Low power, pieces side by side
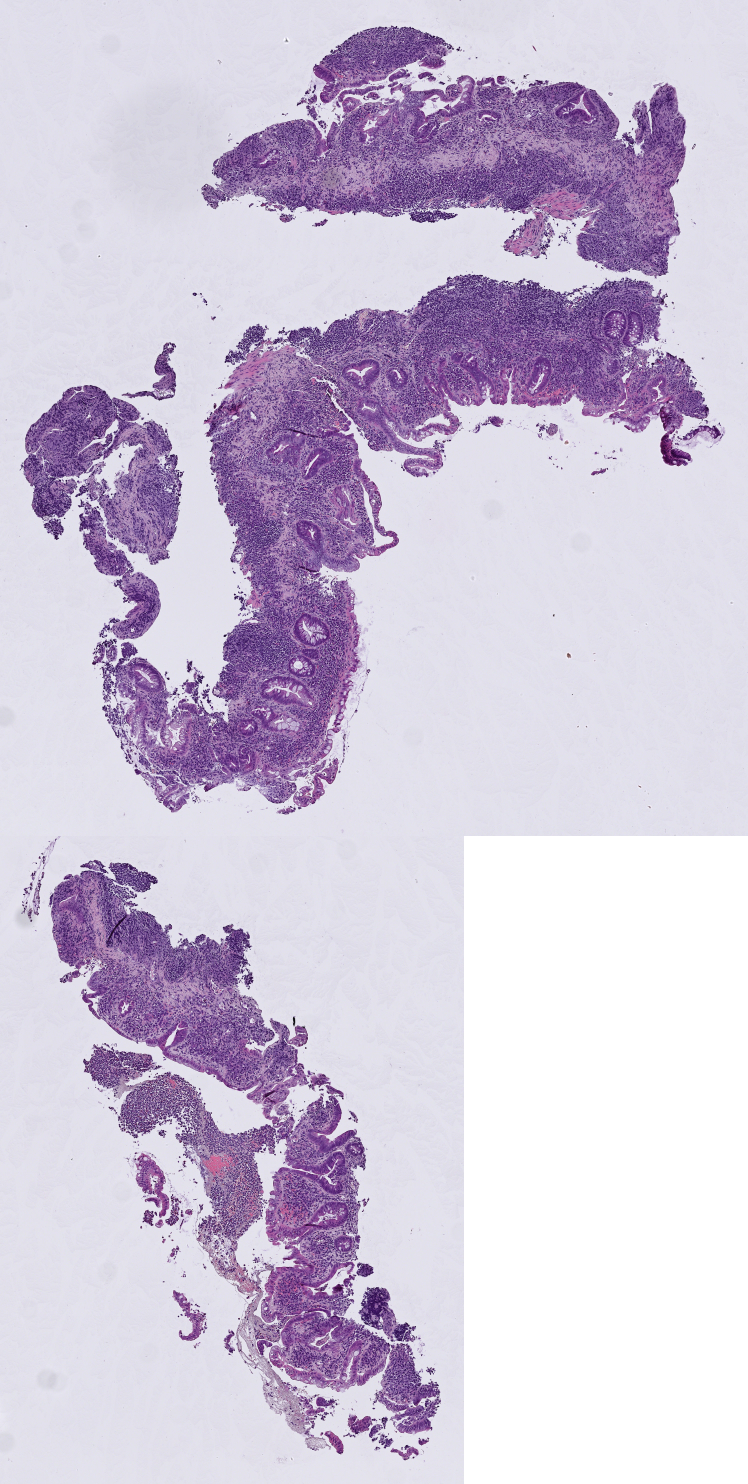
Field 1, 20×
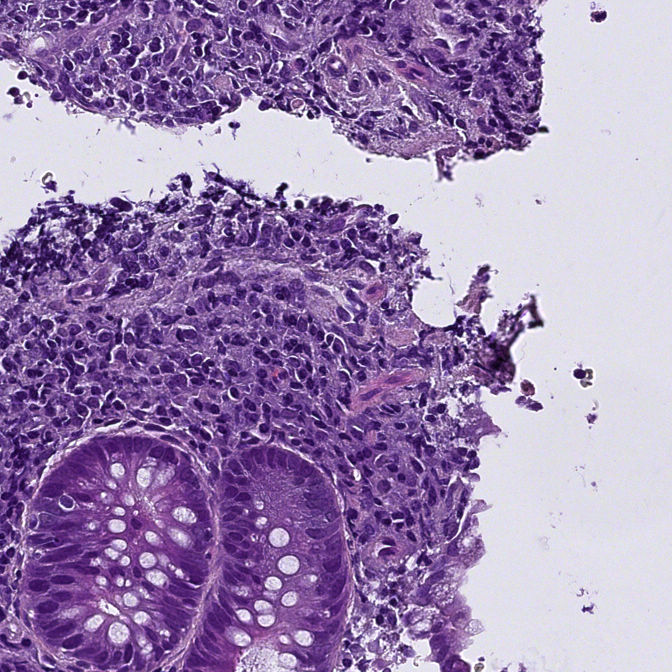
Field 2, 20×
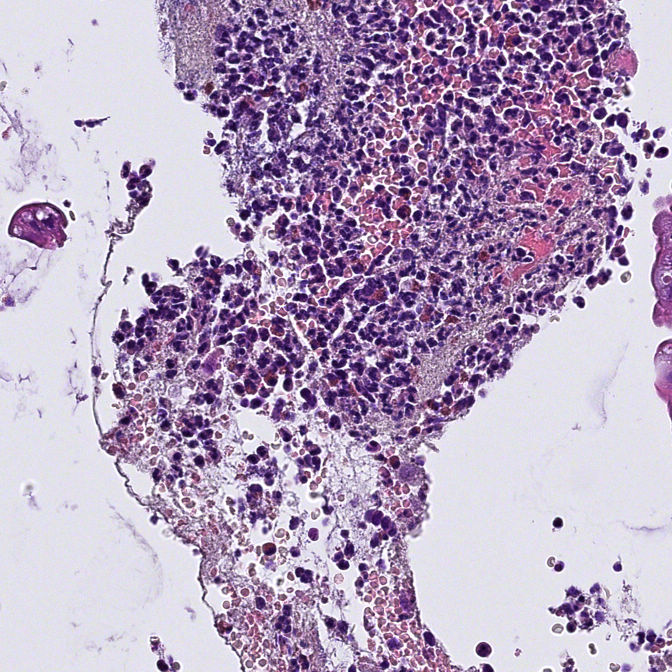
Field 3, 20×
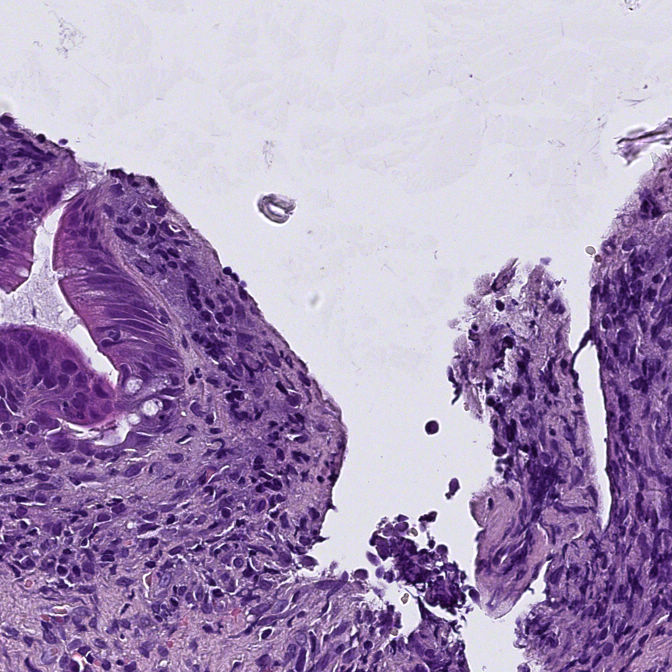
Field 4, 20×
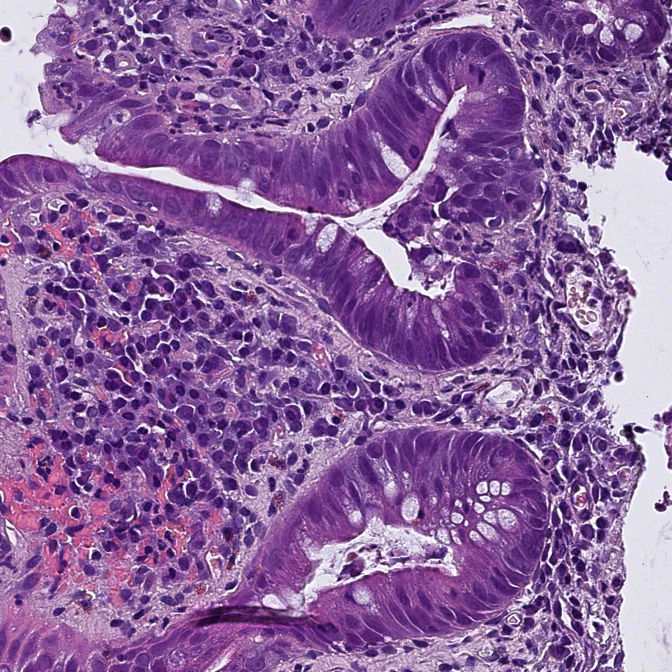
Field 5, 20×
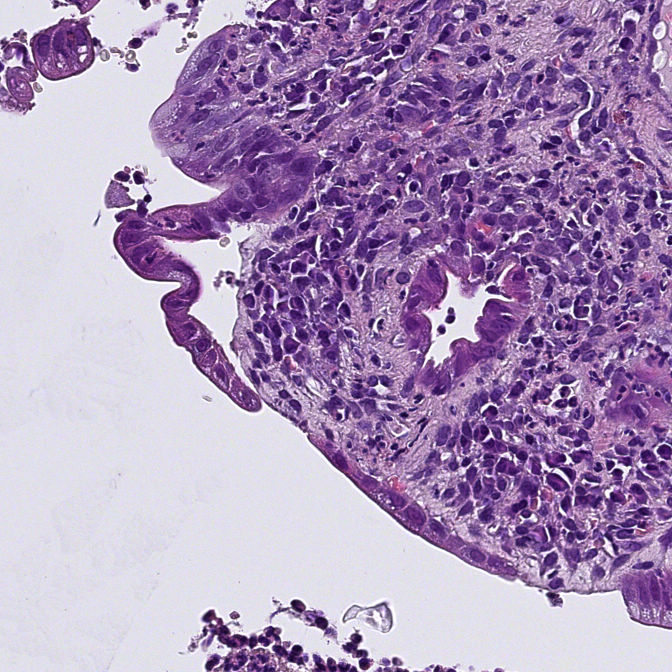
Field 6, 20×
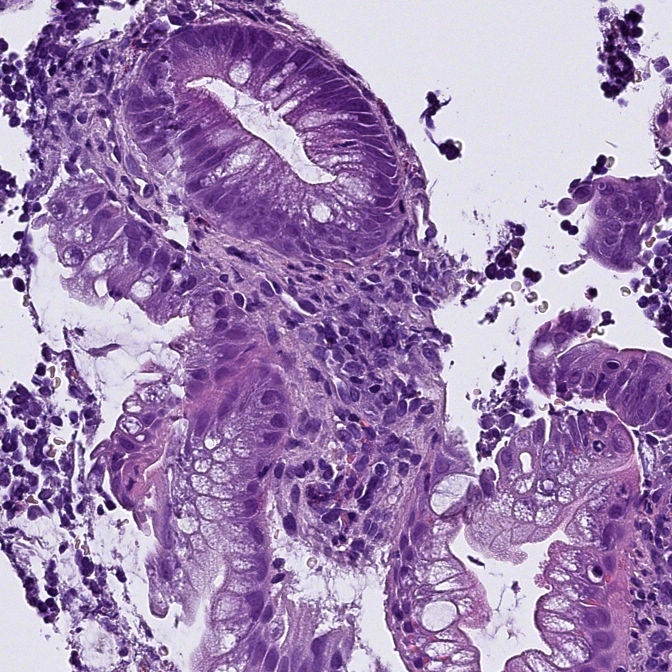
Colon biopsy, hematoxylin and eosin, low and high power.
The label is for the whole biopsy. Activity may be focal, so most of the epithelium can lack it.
Active colitis: neutrophils are present within the epithelium.